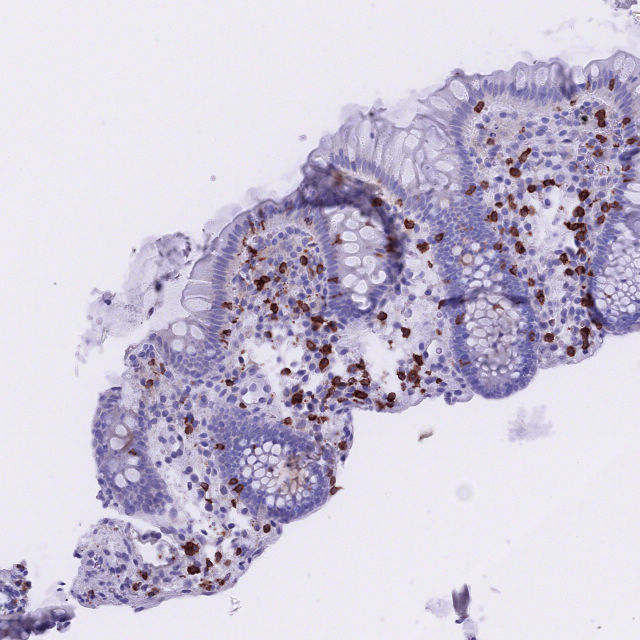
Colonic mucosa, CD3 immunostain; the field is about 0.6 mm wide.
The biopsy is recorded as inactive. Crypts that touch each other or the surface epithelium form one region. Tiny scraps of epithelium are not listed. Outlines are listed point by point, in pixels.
Epithelium:
639,57 619,50 584,67 552,58 490,74 460,70 428,97 411,125 397,126 378,110 349,117 308,156 295,190 237,214 204,246 182,292 187,315 148,335 154,351 191,378 220,365 243,252 260,234 284,224 316,238 335,318 350,324 373,315 402,275 404,245 373,186 357,178 362,176 427,224 449,342 467,383 485,399 519,392 537,373 537,313 494,227 469,132 492,105 543,111 585,96 611,104 626,140 620,181 586,267 585,304 607,331 638,329
115,387 99,402 93,419 96,481 124,515 154,519 168,512 174,500 151,457 150,396 141,392 128,401 124,390
214,411 209,430 220,476 248,509 290,522 326,502 332,471 318,445 229,404
74,611 68,607 53,606 26,615 0,616 0,639 29,639 31,636 42,636 58,626 69,623 74,618
Epithelium makes up about 45% of the tissue, in 4 regions, 2 cut by the border.